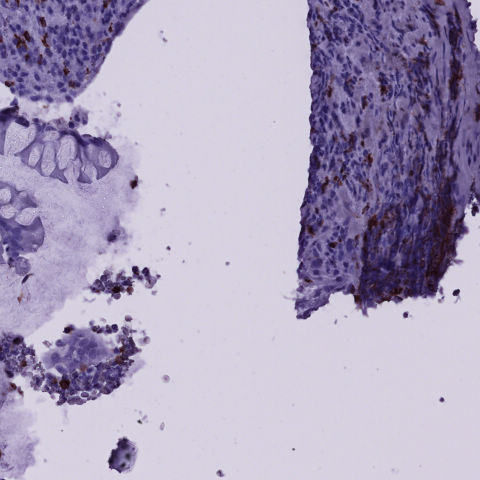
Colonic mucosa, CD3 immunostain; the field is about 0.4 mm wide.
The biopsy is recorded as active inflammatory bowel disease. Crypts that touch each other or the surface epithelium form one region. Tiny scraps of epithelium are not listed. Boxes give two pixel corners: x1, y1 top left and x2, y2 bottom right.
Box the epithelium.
x1=0 y1=105 x2=121 y2=190
x1=0 y1=171 x2=47 y2=278
x1=47 y1=330 x2=110 y2=375
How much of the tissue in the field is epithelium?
About 10%.